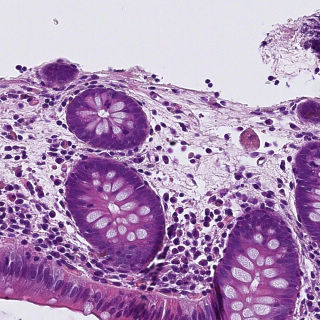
Colon biopsy, H&E, 10×.
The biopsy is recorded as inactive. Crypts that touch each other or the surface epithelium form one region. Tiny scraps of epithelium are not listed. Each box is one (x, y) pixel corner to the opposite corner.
Epithelium makes up about 40% of the tissue, in 6 regions, 3 cut by the border.
Epithelium:
(39, 60) to (79, 91)
(67, 87) to (149, 151)
(296, 100) to (319, 126)
(0, 208) to (303, 319)
(66, 157) to (166, 271)
(293, 142) to (319, 247)